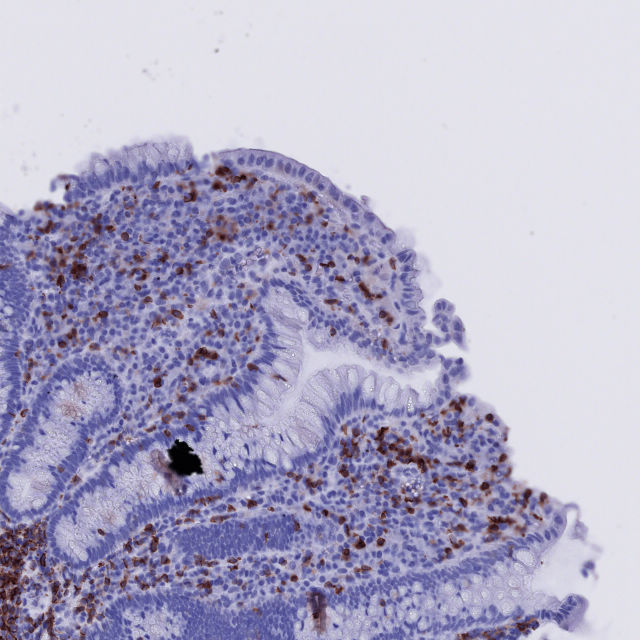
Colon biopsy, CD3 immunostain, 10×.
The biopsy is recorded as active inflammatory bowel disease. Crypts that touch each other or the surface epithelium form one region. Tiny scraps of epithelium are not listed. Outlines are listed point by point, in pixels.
Epithelium:
0,206 0,444 10,434 19,408 20,341 33,302 28,277 13,259 16,217
413,245 291,157 261,148 216,150 212,158 224,170 279,175 361,223 397,263 405,335 390,345 315,303 299,284 265,280 254,294 263,325 259,354 179,414 171,430 115,453 54,512 43,534 54,556 82,570 153,521 289,477 325,455 354,416 412,419 440,409 472,370 463,357 439,349 454,344 468,352 470,340 453,303 440,298 426,308
203,163 197,159 191,146 181,140 144,141 118,151 97,154 85,168 61,179 63,197 70,203 78,203 114,187 148,178 166,178 199,171
98,354 61,365 26,413 0,474 0,506 17,521 32,521 48,511 83,465 96,437 122,411 121,380
589,603 579,594 544,601 528,587 565,533 572,509 539,501 516,534 442,569 316,588 241,609 224,609 178,588 134,592 114,601 87,639 414,639 503,622 574,632
332,536 329,525 293,514 262,514 244,519 220,518 207,525 189,528 175,539 184,554 199,561 215,561 325,544
Epithelium makes up about 45% of the tissue, in 6 regions, 3 cut by the border.